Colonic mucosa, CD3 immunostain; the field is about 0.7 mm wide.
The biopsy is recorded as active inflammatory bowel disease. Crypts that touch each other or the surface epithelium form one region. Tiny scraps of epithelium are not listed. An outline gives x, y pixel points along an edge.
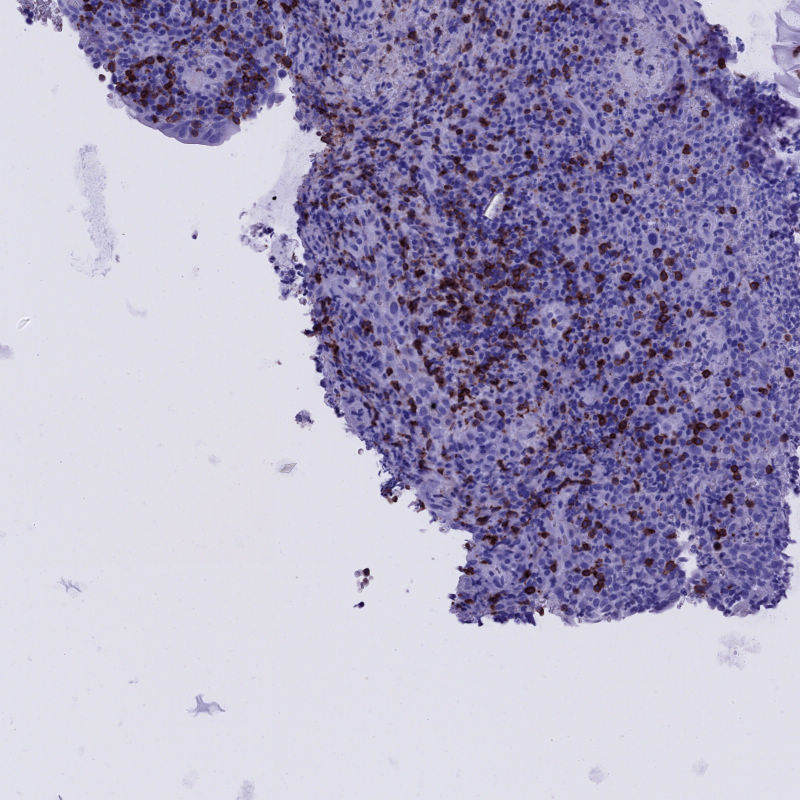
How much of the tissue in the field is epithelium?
Under 5%.
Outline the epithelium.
121,97 121,101 140,123 182,143 207,143 208,146 218,146 233,135 241,124 238,117 216,122 197,119 168,121 145,111 126,95
799,0 789,0 784,10 775,16 771,57 779,70 762,85 777,103 785,107 785,114 794,126 799,123